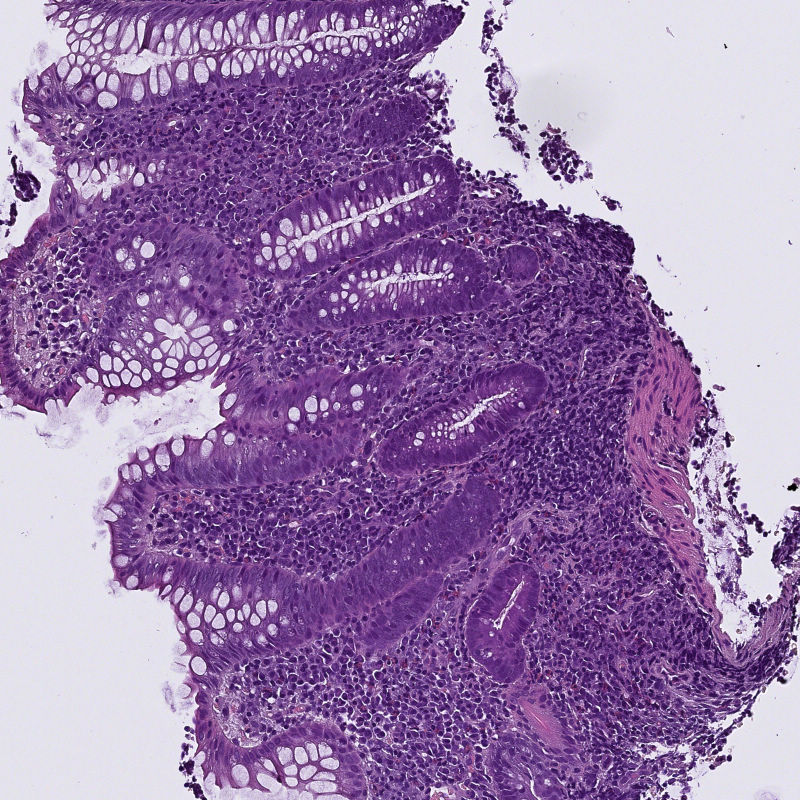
Colonic mucosa, H&E; the field is about 0.7 mm wide.
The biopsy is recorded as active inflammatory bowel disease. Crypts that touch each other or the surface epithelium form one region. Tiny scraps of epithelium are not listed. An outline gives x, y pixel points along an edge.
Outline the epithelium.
51,0 53,19 67,29 69,51 25,81 22,110 53,148 57,180 46,211 0,261 2,392 15,406 45,414 65,409 85,386 100,389 106,403 162,397 207,376 212,388 224,386 217,426 201,437 137,447 119,468 105,506 114,577 128,590 156,591 182,626 187,685 196,705 196,755 206,779 260,791 266,776 316,799 365,799 361,762 336,728 308,722 243,747 220,727 216,697 225,677 247,660 300,646 370,607 365,649 395,643 432,606 442,570 485,539 500,505 497,492 482,478 469,480 439,513 400,529 328,583 269,565 199,562 153,551 146,526 157,495 286,482 335,464 360,439 368,416 400,390 401,369 324,368 287,384 262,377 246,348 233,256 207,234 165,217 124,229 88,258 105,315 90,350 54,385 22,370 12,295 27,264 59,230 153,188 210,174 210,160 188,153 77,153 60,134 55,112 109,114 208,91 351,78 387,60 430,53 461,24 462,12 422,0; excluding 170,57 169,60 157,62 153,66 150,66 146,71 141,73 120,71 117,68 116,59 118,57 129,55 138,57 144,51 149,51 159,57 166,55
421,101 404,96 357,113 349,126 357,140 367,146 399,141 424,122 426,112
460,179 449,161 433,156 316,192 281,210 246,248 249,269 265,278 297,280 448,220 458,208
540,262 525,246 508,248 487,265 458,243 417,239 344,269 292,311 289,321 313,332 472,312 503,294 494,277 523,283
543,372 518,363 465,379 450,398 391,433 378,454 382,470 407,474 478,455 539,404 547,385
523,562 509,563 495,573 466,627 467,646 474,659 506,684 524,672 527,654 523,637 534,622 540,603 539,575
520,685 504,699 516,727 540,743 515,735 500,741 487,760 500,799 569,799 561,778 576,764 579,750 566,707 539,686
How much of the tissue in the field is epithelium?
About 40%.